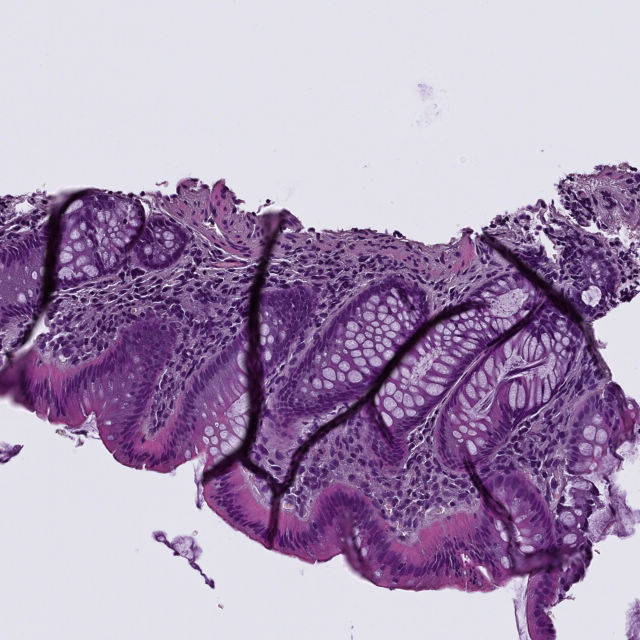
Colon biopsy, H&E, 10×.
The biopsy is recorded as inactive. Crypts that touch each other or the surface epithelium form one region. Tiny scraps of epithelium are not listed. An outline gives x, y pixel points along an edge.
Epithelium:
638,405 617,384 591,394 571,419 562,493 553,511 524,474 499,473 480,485 475,510 432,522 408,543 349,486 333,486 308,513 263,503 244,477 253,439 285,449 300,439 303,424 351,402 364,412 373,468 396,472 407,457 409,434 446,396 435,437 442,462 467,473 487,465 525,418 552,403 575,368 585,319 602,312 618,288 617,270 593,249 569,260 572,284 566,289 521,268 489,279 436,314 418,284 396,276 378,281 333,318 278,380 270,404 265,379 288,356 319,301 301,285 262,293 250,303 243,330 190,379 167,427 153,438 145,432 149,404 178,338 165,322 139,321 99,359 78,367 50,366 28,354 3,365 0,356 1,396 54,424 76,428 92,420 123,465 168,474 200,460 209,507 270,550 309,563 341,555 361,576 391,590 486,593 526,579 532,639 557,637 552,609 586,576 592,559 590,519 603,504 598,484 623,462 623,446 632,442
187,232 169,217 148,214 132,196 94,189 70,194 51,210 47,223 0,245 0,334 41,316 57,290 114,275 130,264 152,271 172,268 186,252
Epithelium makes up about 55% of the tissue, in 2 regions, 2 cut by the border.